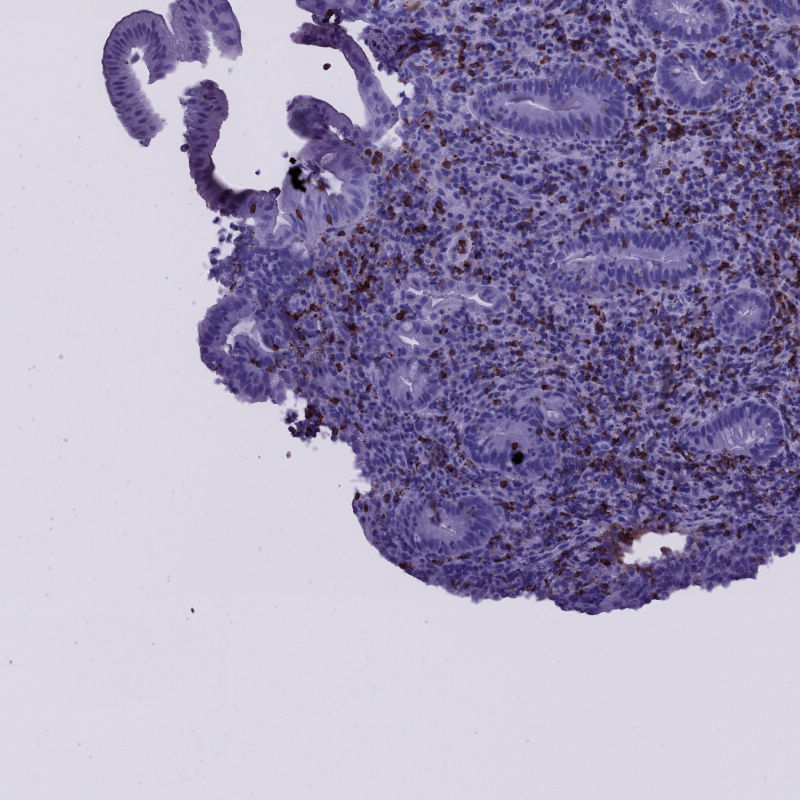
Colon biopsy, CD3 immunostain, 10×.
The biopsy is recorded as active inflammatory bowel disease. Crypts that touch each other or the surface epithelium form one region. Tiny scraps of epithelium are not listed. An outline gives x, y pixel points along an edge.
Epithelium makes up about 30% of the tissue, in 13 regions, 4 cut by the border.
Epithelium:
(226, 0) (179, 0) (168, 19) (139, 11) (120, 21) (104, 45) (102, 73) (111, 103) (135, 139) (152, 139) (159, 131) (159, 120) (142, 90) (134, 65) (142, 61) (149, 80) (161, 81) (181, 63) (205, 62) (210, 55) (209, 33) (220, 51) (236, 54) (241, 48) (241, 31)
(370, 0) (294, 0) (311, 20) (303, 22) (290, 37) (298, 44) (329, 48) (343, 55) (368, 118) (362, 127) (322, 100) (303, 96) (292, 100) (286, 107) (288, 123) (308, 142) (288, 161) (290, 167) (300, 167) (298, 178) (305, 181) (304, 192) (292, 188) (287, 174) (280, 188) (235, 191) (221, 183) (214, 174) (212, 154) (228, 113) (226, 96) (212, 82) (204, 81) (191, 90) (184, 122) (190, 170) (205, 201) (213, 210) (252, 219) (253, 236) (259, 244) (283, 248) (301, 261) (315, 254) (316, 241) (327, 227) (351, 223) (364, 212) (364, 150) (398, 119) (398, 109) (384, 92) (365, 53) (340, 26) (346, 17) (364, 16)
(626, 94) (618, 80) (605, 72) (569, 64) (551, 70) (543, 78) (483, 88) (472, 107) (494, 126) (528, 138) (606, 138) (624, 121)
(633, 0) (637, 20) (665, 38) (703, 43) (729, 27) (730, 12) (722, 0)
(658, 70) (658, 82) (663, 90) (687, 109) (715, 106) (745, 86) (753, 76) (753, 71) (746, 65) (706, 58) (689, 51) (665, 57)
(760, 0) (784, 20) (799, 22) (799, 0)
(711, 246) (695, 230) (593, 231) (558, 249) (545, 277) (555, 290) (594, 298) (675, 286) (707, 267)
(236, 293) (213, 307) (202, 322) (201, 358) (240, 397) (281, 404) (294, 390) (286, 362) (275, 348) (260, 345) (243, 331) (235, 332) (240, 324) (251, 321) (257, 309) (256, 297)
(506, 294) (484, 284) (454, 279) (411, 278) (398, 296) (417, 313) (418, 318) (402, 318) (386, 334) (388, 353) (378, 375) (378, 388) (383, 400) (397, 410) (426, 407) (441, 389) (439, 375) (424, 359) (437, 348) (440, 341) (434, 324) (447, 314) (462, 311) (505, 316) (512, 309) (512, 302)
(740, 291) (732, 294) (719, 307) (715, 323) (728, 335) (750, 339) (767, 329) (771, 316) (770, 305) (758, 293)
(391, 517) (396, 532) (415, 552) (443, 556) (478, 547) (500, 526) (496, 508) (480, 497) (448, 500) (427, 494) (410, 499)
(548, 388) (522, 389) (505, 406) (473, 420) (463, 439) (471, 459) (521, 478) (535, 478) (550, 470) (556, 459) (555, 433) (570, 423) (574, 409) (561, 393)
(784, 430) (774, 410) (748, 401) (691, 426) (681, 436) (681, 443) (699, 451) (734, 449) (744, 460) (762, 463) (782, 447)